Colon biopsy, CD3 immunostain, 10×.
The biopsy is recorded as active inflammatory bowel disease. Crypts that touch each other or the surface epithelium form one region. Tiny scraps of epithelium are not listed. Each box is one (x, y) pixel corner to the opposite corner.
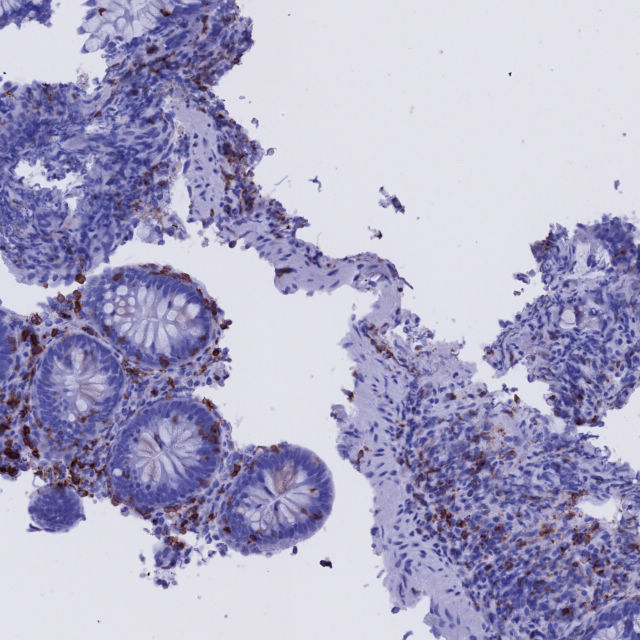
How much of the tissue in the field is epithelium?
About 20%.
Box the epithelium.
(0, 0) to (51, 27)
(79, 0) to (218, 51)
(0, 318) to (17, 382)
(34, 334) to (124, 452)
(85, 265) to (213, 368)
(29, 485) to (82, 531)
(105, 399) to (221, 509)
(220, 446) to (334, 554)
(579, 597) to (639, 639)